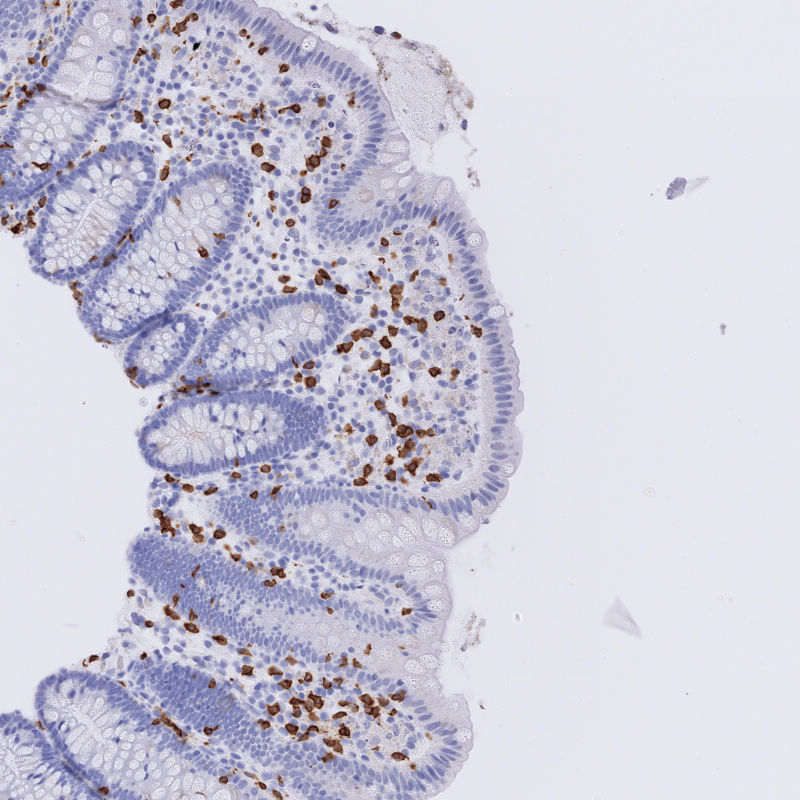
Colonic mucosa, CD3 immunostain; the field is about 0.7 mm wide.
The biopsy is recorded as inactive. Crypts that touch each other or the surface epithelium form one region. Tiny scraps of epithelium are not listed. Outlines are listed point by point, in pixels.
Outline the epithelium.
82,0 0,133 0,205 45,194 27,246 33,272 59,286 87,280 78,319 98,343 126,346 124,373 145,390 174,378 201,329 187,308 232,257 259,168 244,157 215,161 153,200 150,147 127,139 89,153 123,101 150,0
0,48 4,43 18,39 48,10 50,0 0,0
168,0 192,22 235,29 281,73 317,79 356,116 359,148 313,201 309,228 335,250 370,248 404,225 441,239 480,345 484,447 477,476 450,494 317,483 223,491 213,502 212,520 254,547 396,590 407,602 398,613 156,534 138,538 127,555 132,573 177,618 408,711 429,743 420,758 371,765 316,740 284,739 226,683 144,655 131,677 178,722 298,799 428,799 450,785 474,740 466,698 446,697 439,680 454,606 448,553 490,523 522,457 520,360 511,315 491,282 486,233 451,177 418,170 381,75 355,52 256,0
349,307 325,293 300,291 222,314 194,359 197,391 161,408 142,428 145,461 178,477 199,477 321,440 329,429 321,407 266,386 324,354 354,322; excluding 215,427 218,435 216,439 207,436 202,431 194,431 191,434 193,438 196,438 203,443 207,449 206,452 198,453 193,448 188,447 185,450 184,455 180,455 176,452 172,455 166,454 166,450 173,446 171,441 166,440 168,433 171,430 180,432 187,429 189,426 186,420 187,413 198,412 202,420
0,713 0,799 273,799 86,668 38,684 36,721
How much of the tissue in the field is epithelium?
About 60%.